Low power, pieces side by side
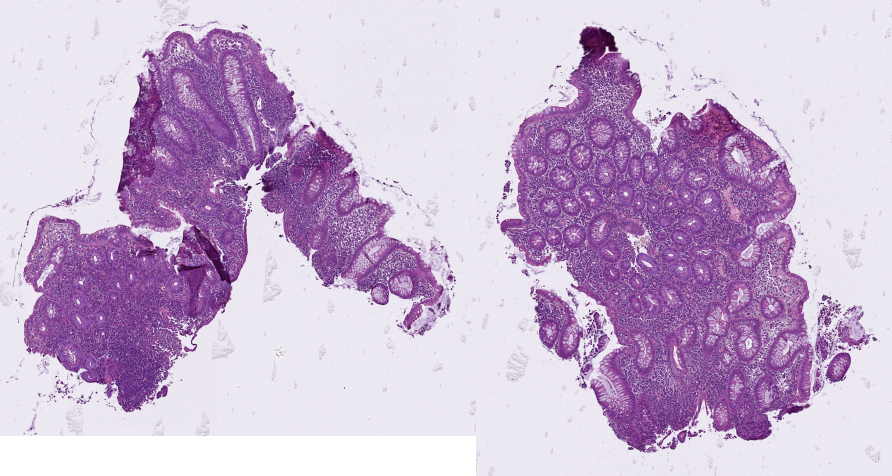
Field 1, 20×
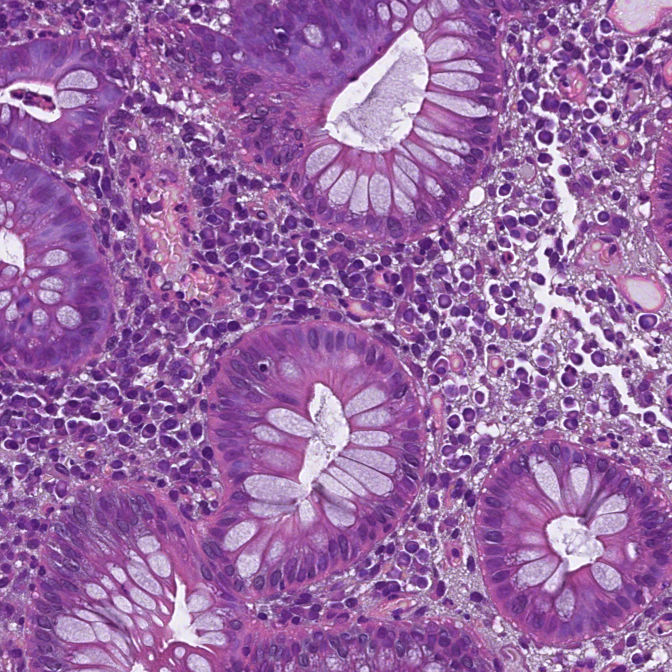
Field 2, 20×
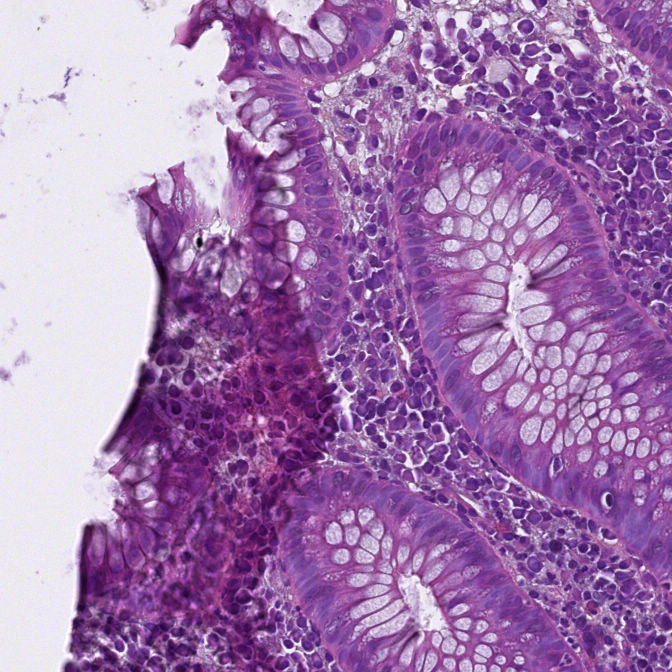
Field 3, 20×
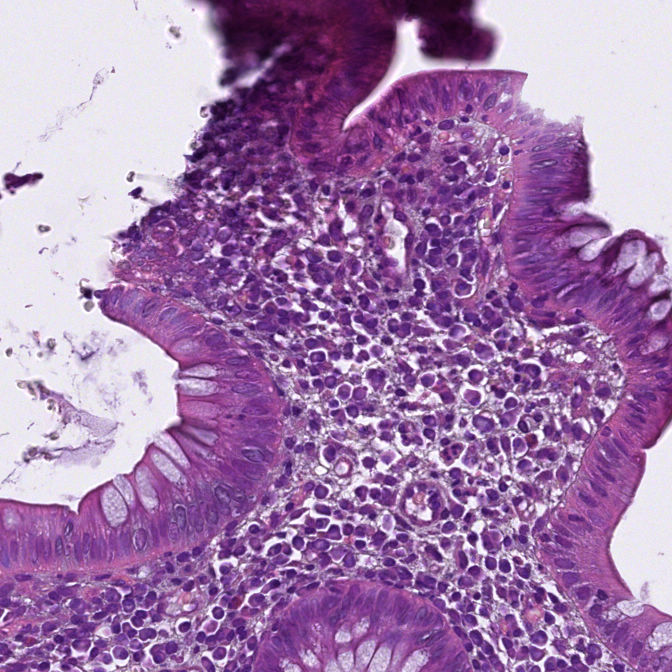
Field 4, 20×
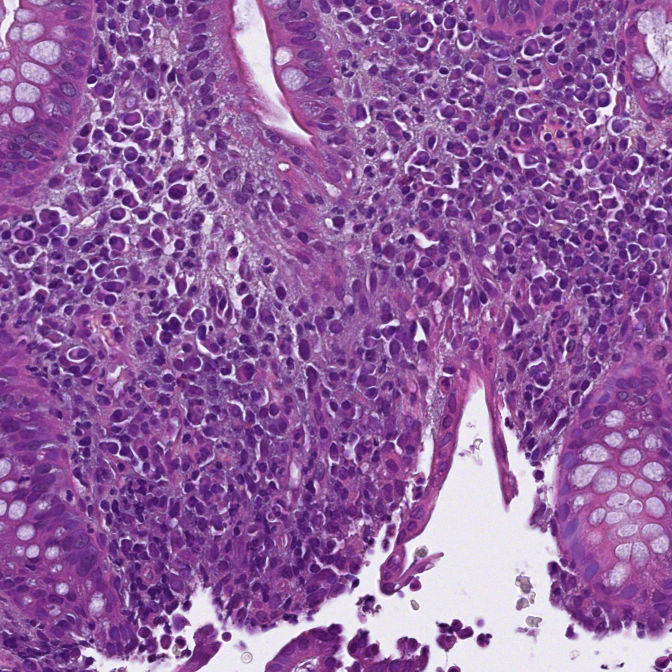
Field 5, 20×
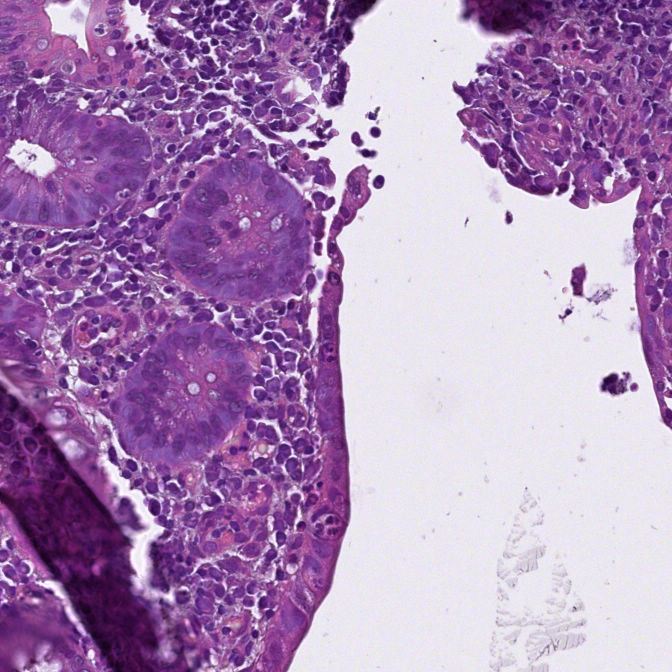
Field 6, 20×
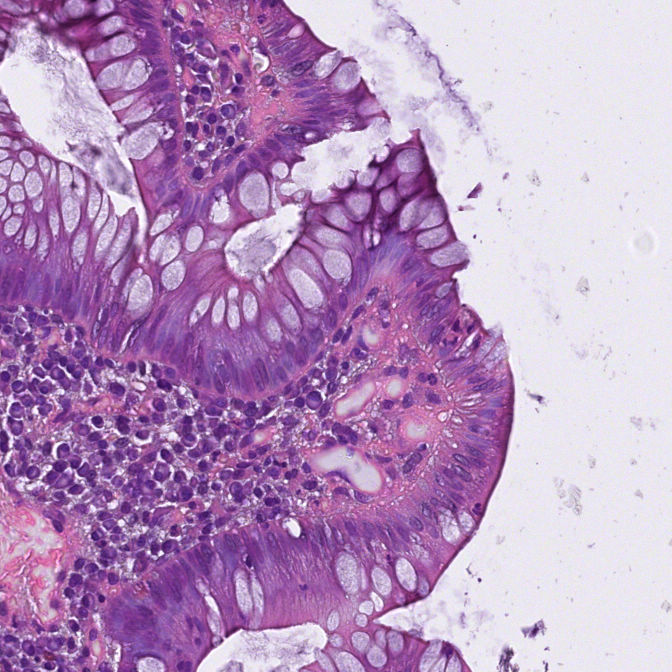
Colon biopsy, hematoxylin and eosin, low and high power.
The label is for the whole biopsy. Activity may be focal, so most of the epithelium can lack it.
Active colitis: neutrophils are present within the epithelium.